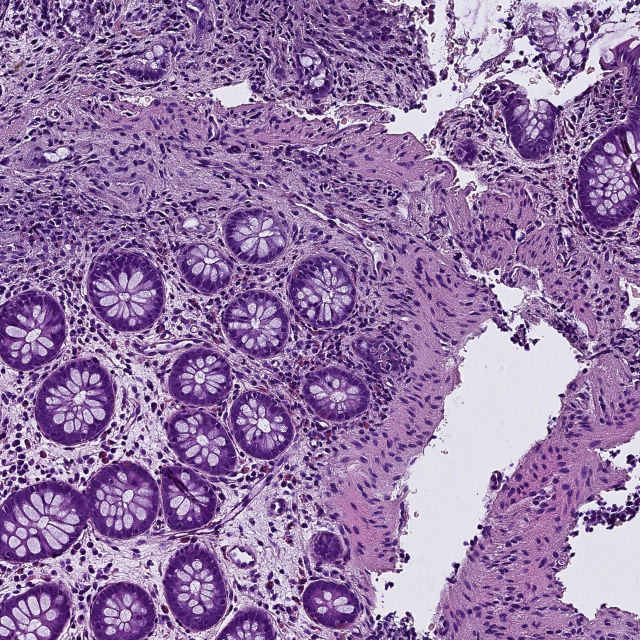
Colon biopsy, H&E, 10×.
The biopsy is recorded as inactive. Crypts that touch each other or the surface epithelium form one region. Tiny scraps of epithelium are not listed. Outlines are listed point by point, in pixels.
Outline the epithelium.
55,0 56,8 66,21 68,28 75,32 79,31 86,23 90,14 86,0
169,46 160,40 153,42 144,51 130,60 124,61 120,68 127,75 141,82 153,82 161,79 167,73 171,64
181,0 180,6 193,22 197,34 203,35 207,30 209,20 209,8 206,0
299,48 293,61 296,81 306,93 316,98 324,97 333,82 329,62 315,46
484,88 481,99 488,104 501,104 506,128 520,156 528,161 546,157 555,137 558,108 546,99 532,101 517,85 508,81
537,6 523,21 529,43 537,52 532,61 560,88 586,69 590,55 589,39 582,33 564,42 559,33 562,17 556,7 542,9
635,38 607,50 599,59 604,69 627,75 632,90 628,118 603,136 578,168 580,208 591,225 603,231 617,228 639,208 639,40
105,255 93,266 87,280 87,294 96,313 105,323 126,333 153,326 166,302 157,268 138,253
193,241 183,247 180,253 180,271 190,285 204,294 214,294 231,282 233,265 217,247 206,241
240,209 227,219 224,226 226,243 231,251 250,265 275,261 289,243 287,223 261,207
318,254 304,259 294,270 288,298 307,324 318,329 330,329 342,324 352,313 358,292 354,278 344,264 336,258
461,138 458,140 457,145 451,150 449,158 459,166 471,165 479,157 477,143 471,138
35,290 14,298 0,312 1,358 21,372 51,362 67,335 66,317 58,303
94,358 69,362 41,387 35,417 52,441 65,446 88,442 111,421 116,408 115,385
195,347 175,362 169,378 169,391 183,403 207,407 222,401 230,392 232,369 217,351
245,292 226,308 222,326 231,343 244,354 257,359 271,358 286,345 289,318 274,295 262,290
306,377 303,396 318,416 332,422 343,422 359,416 367,409 371,399 370,391 353,373 339,367 327,367
229,434 208,413 176,413 167,426 168,442 188,467 165,469 161,489 147,469 126,461 102,469 84,494 60,481 44,481 14,493 0,508 0,557 17,565 59,557 76,542 88,520 105,537 132,539 151,526 160,505 172,529 201,528 215,515 218,502 201,475 226,475 238,461
251,390 244,393 230,411 232,432 246,453 261,460 277,457 291,444 294,425 291,416 274,397
70,594 59,585 44,583 3,602 0,639 57,639 71,615
142,587 128,582 113,583 97,597 90,615 97,639 141,639 152,630 156,610
192,544 170,561 165,571 164,594 177,619 191,630 202,632 217,624 226,611 228,590 215,556 206,548
272,621 265,612 249,608 237,614 216,639 277,639
312,583 303,596 303,607 311,619 335,630 347,629 357,620 362,606 349,586 329,580
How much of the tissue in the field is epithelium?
About 25%.